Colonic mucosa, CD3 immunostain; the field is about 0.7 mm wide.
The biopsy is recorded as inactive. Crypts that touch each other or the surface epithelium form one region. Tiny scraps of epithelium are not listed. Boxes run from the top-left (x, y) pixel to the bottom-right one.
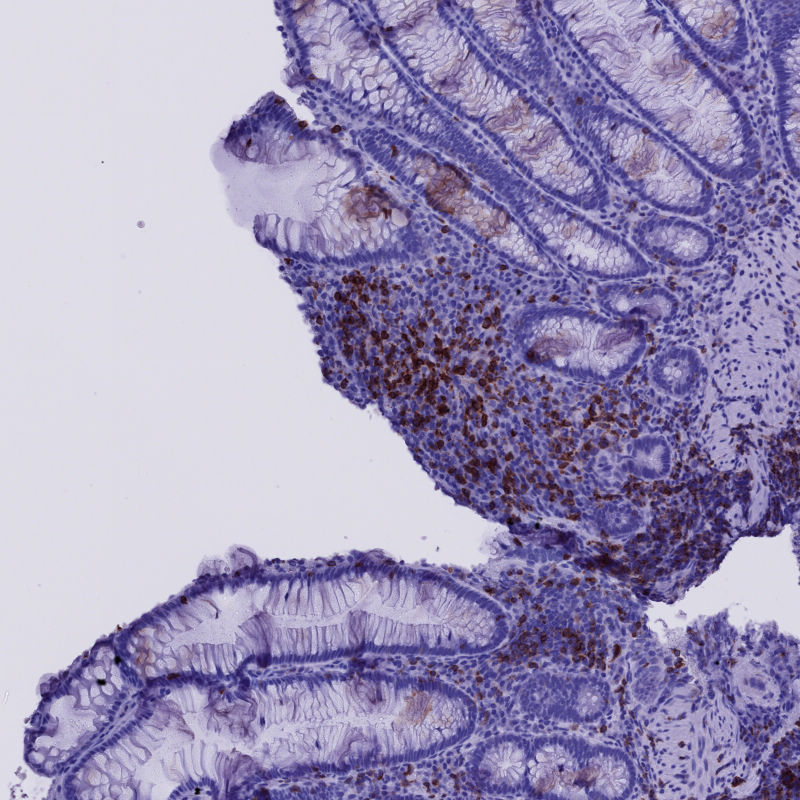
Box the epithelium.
(225, 95) to (435, 268)
(277, 0) to (761, 382)
(659, 0) to (749, 65)
(762, 0) to (799, 183)
(651, 347) to (707, 397)
(587, 501) to (641, 537)
(625, 436) to (672, 480)
(24, 549) to (508, 799)
(489, 532) to (576, 563)
(632, 636) to (666, 705)
(466, 734) to (637, 799)
(519, 672) to (612, 725)
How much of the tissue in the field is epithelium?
About 50%.